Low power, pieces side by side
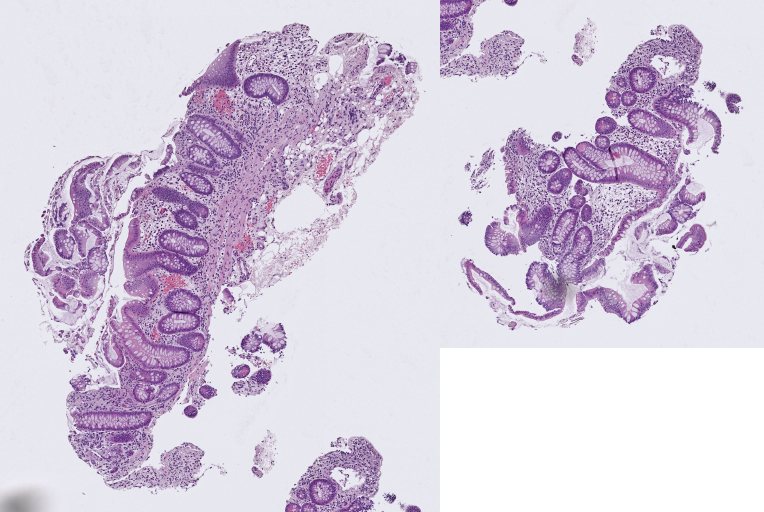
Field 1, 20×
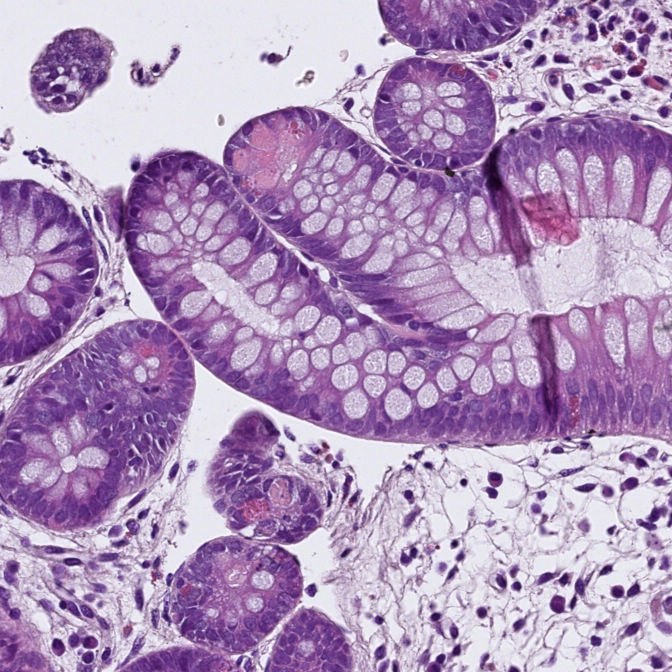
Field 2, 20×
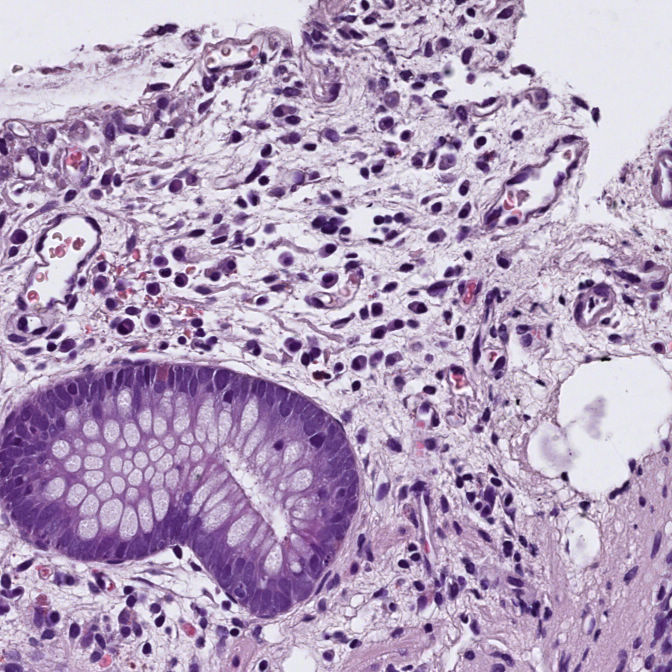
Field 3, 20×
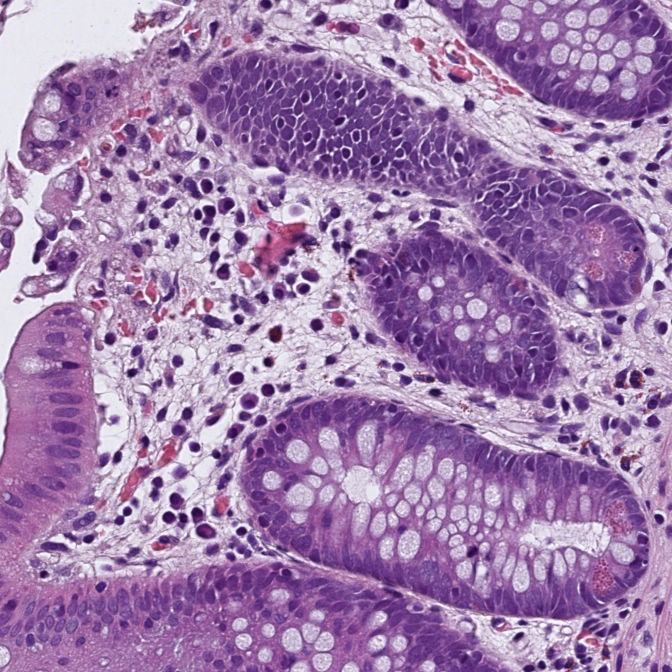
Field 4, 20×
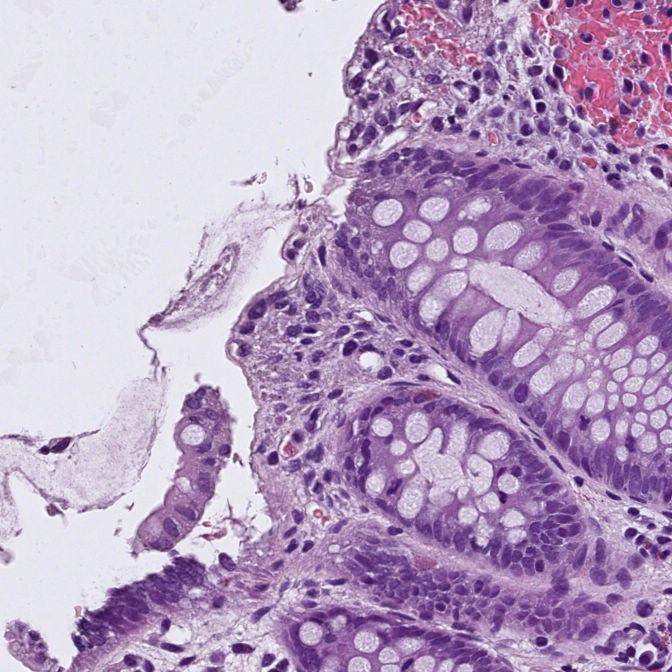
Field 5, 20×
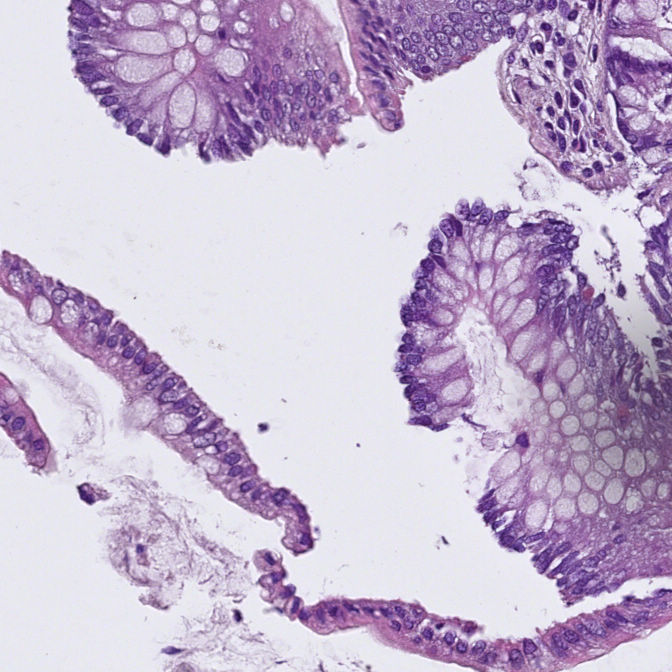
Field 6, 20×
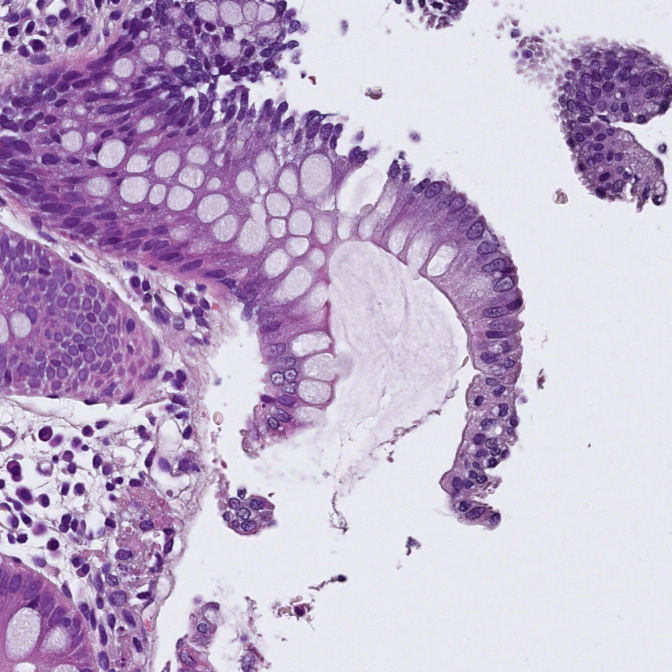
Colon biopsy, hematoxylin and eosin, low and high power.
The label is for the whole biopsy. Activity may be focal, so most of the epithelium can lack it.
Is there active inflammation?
Inactive: the epithelium is free of neutrophils.